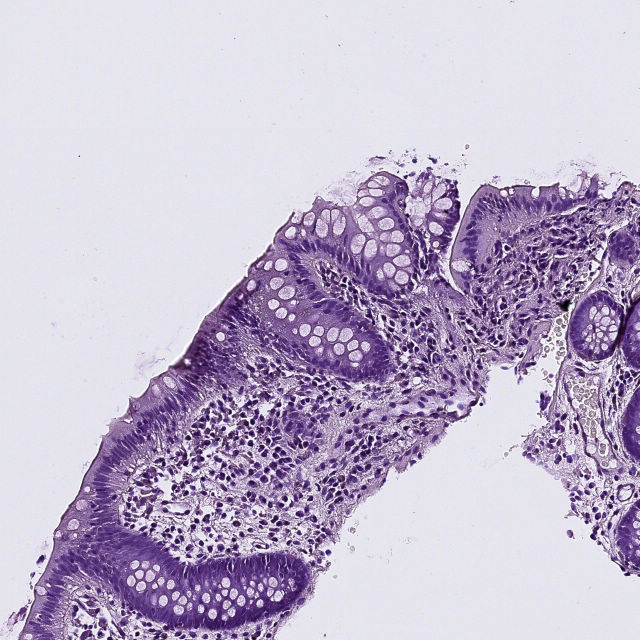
Colonic mucosa, H&E; the field is about 0.6 mm wide.
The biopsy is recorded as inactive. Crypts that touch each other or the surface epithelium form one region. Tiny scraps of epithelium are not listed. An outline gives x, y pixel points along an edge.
Epithelium:
598,180 584,176 576,190 557,183 485,186 462,209 458,182 430,166 412,189 384,171 360,186 352,205 321,200 285,224 273,246 203,322 182,358 153,379 110,428 57,528 18,639 62,639 71,591 81,583 106,586 145,617 184,631 231,631 290,608 311,575 298,556 265,552 183,562 129,530 121,501 133,467 171,440 216,390 240,381 243,363 252,356 282,355 357,383 388,377 393,364 387,343 360,313 324,291 316,261 330,262 369,292 398,301 439,268 451,247 449,273 467,292 492,224 514,227 599,196
616,230 609,237 608,255 610,260 620,268 633,266 639,255 637,246 627,233 622,230
588,296 572,315 568,327 575,352 587,361 598,362 621,350 628,364 639,368 639,294 626,306 605,292
638,500 629,509 617,526 616,542 623,555 629,561 639,567
639,388 624,412 621,425 624,445 631,456 639,460
Epithelium makes up about 40% of the tissue, in 5 regions, 5 cut by the border.